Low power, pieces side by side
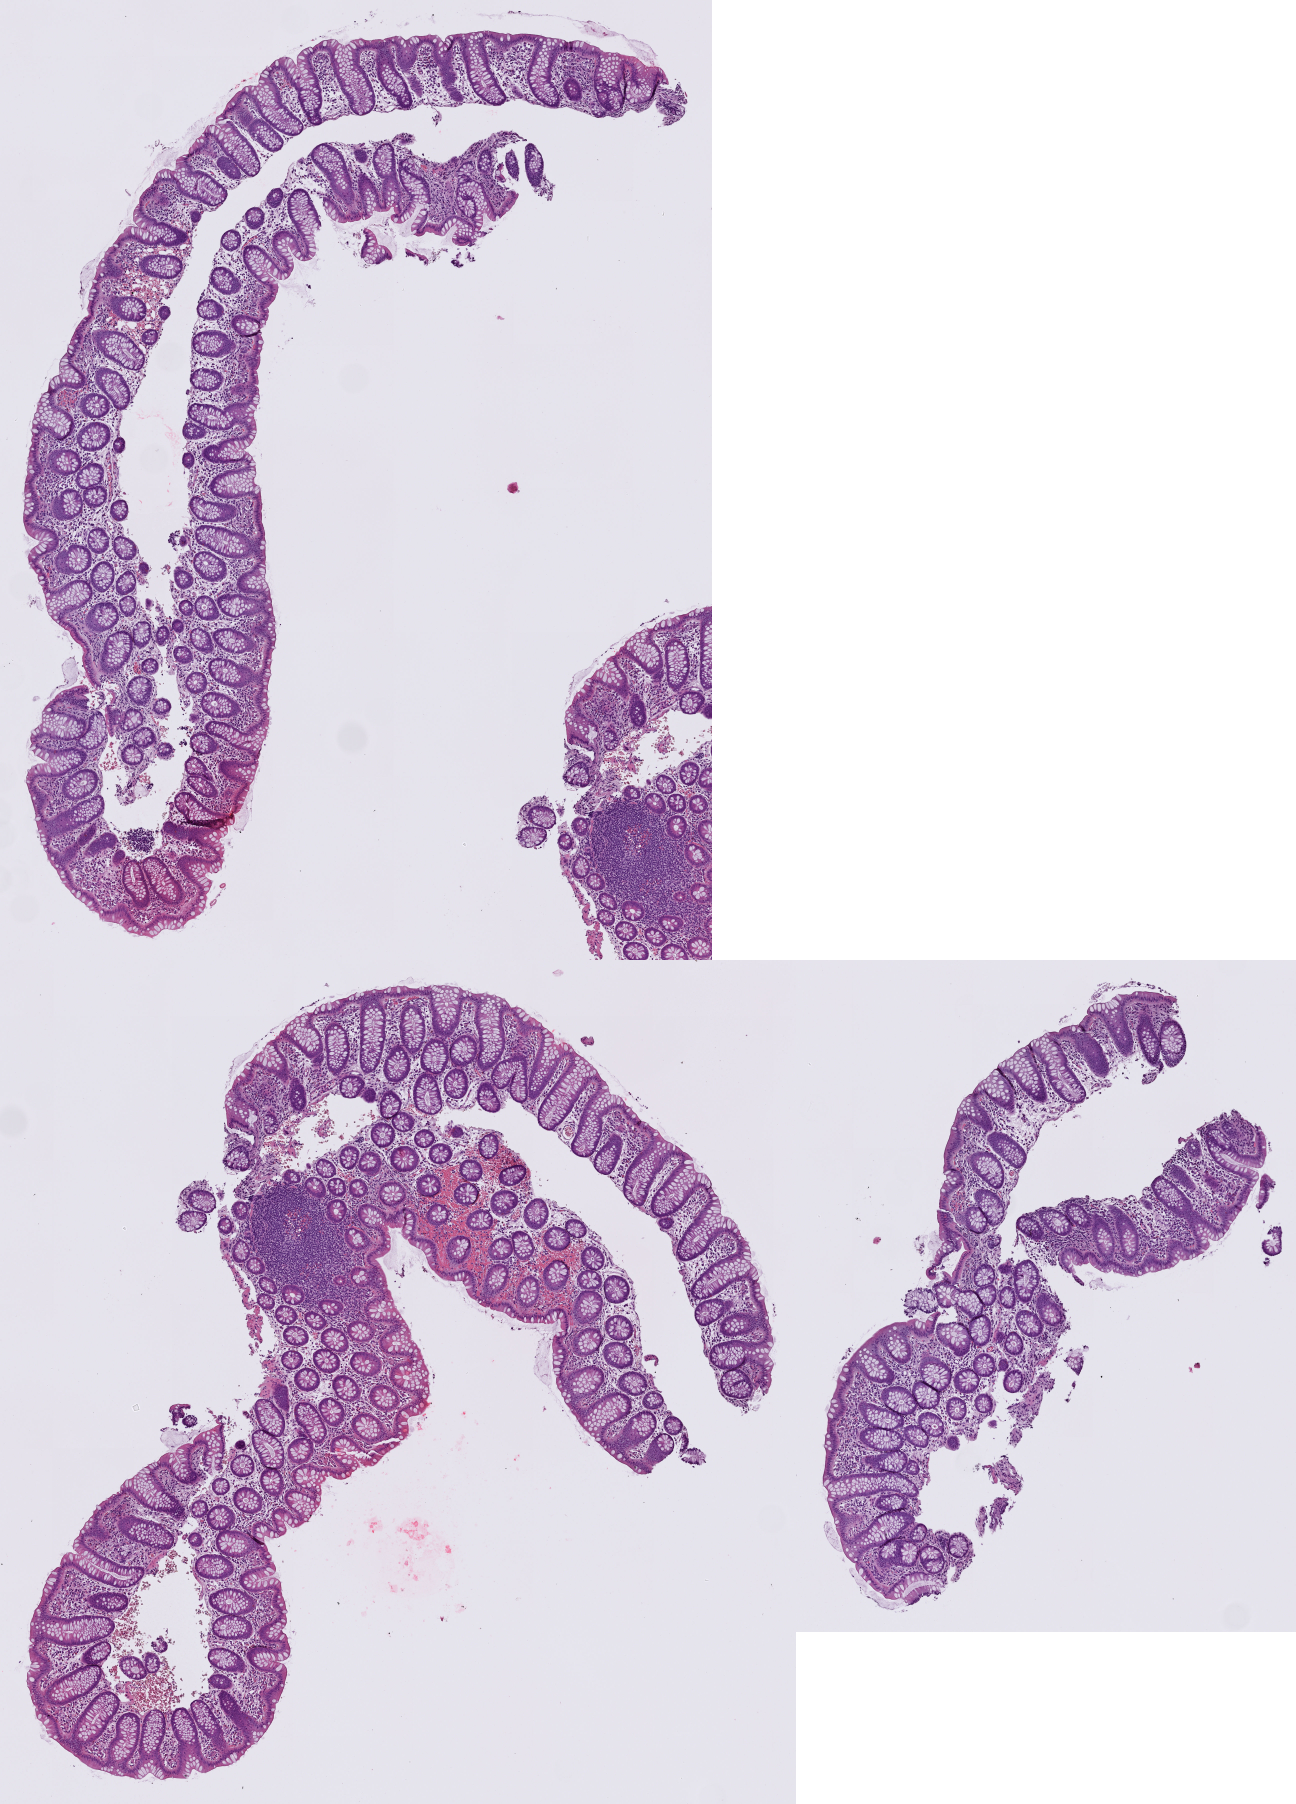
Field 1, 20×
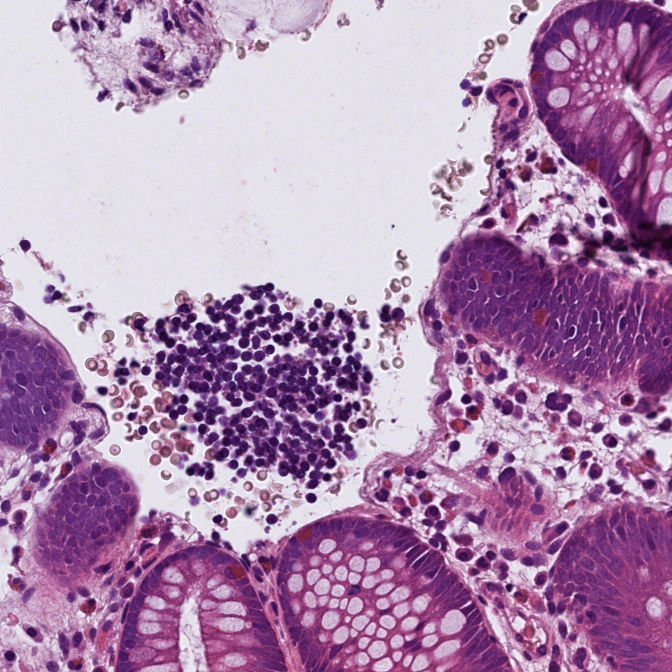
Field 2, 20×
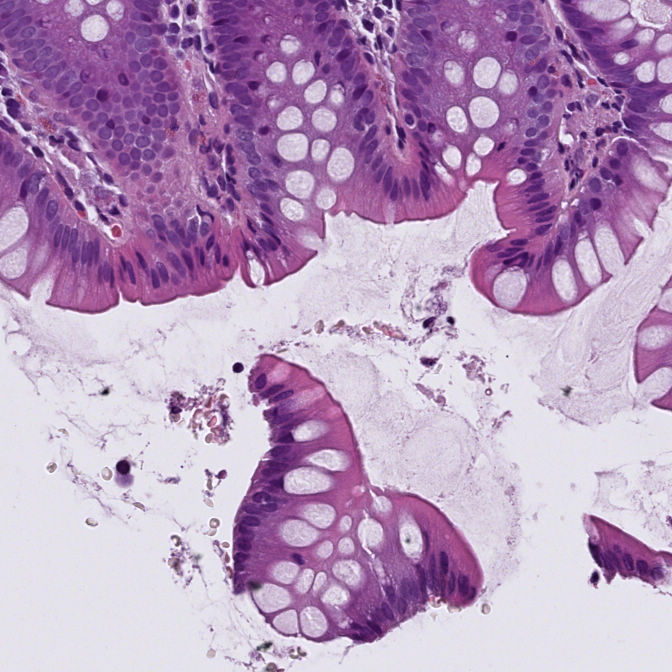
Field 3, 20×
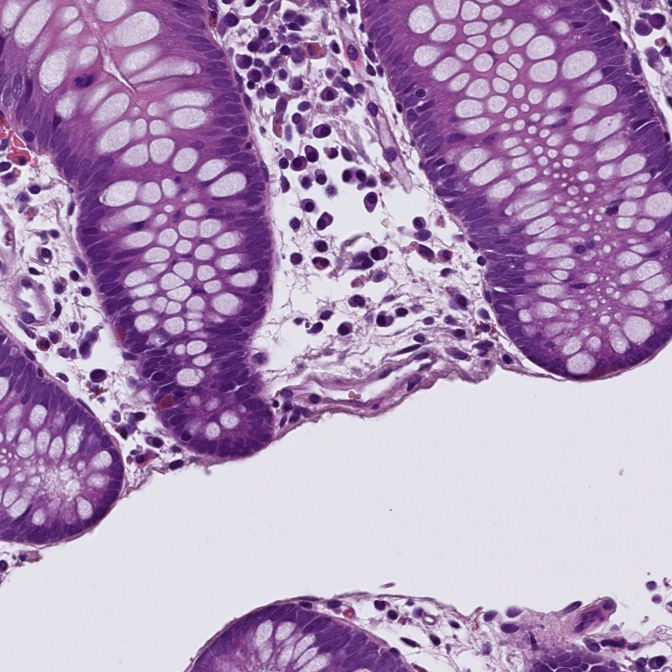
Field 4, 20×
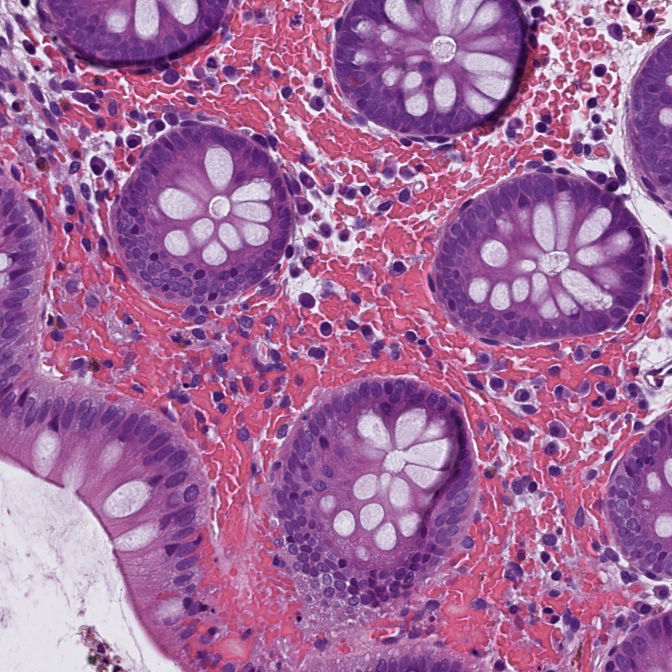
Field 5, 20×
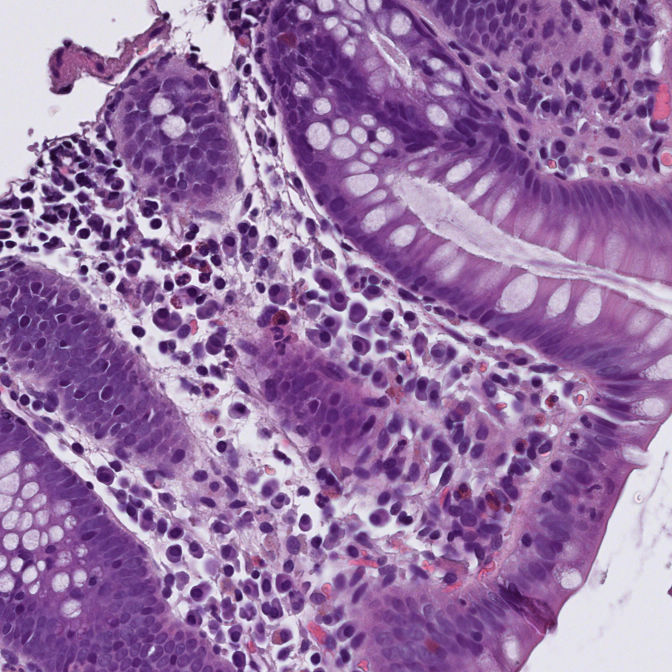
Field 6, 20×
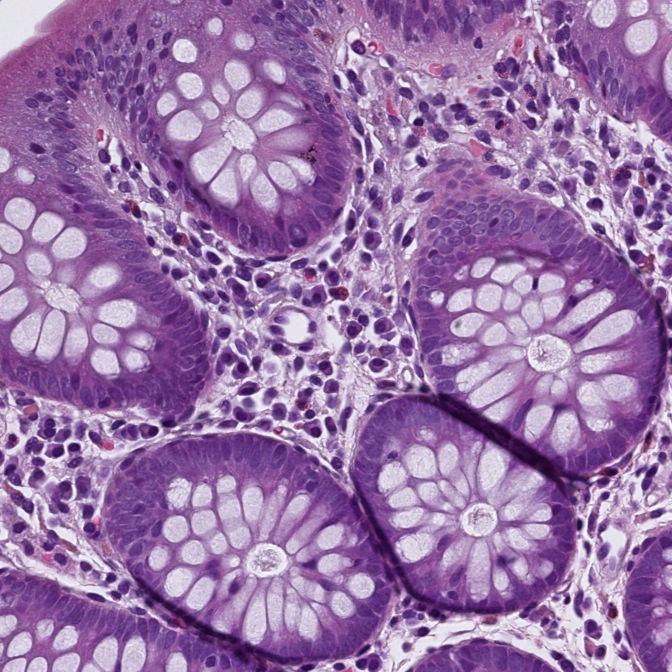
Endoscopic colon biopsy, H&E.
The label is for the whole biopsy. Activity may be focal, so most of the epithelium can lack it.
Colonic mucosa without active inflammation.